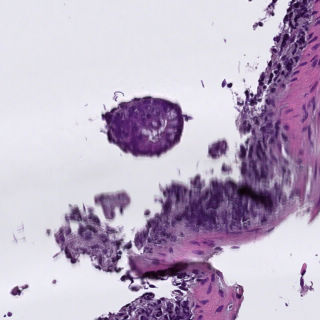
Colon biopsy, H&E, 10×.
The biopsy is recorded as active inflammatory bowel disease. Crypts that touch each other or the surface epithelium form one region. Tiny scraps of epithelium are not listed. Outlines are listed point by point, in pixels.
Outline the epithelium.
124,103 111,116 110,123 117,137 135,154 159,156 181,140 185,118 177,104 154,97
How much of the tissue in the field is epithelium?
About 10%.